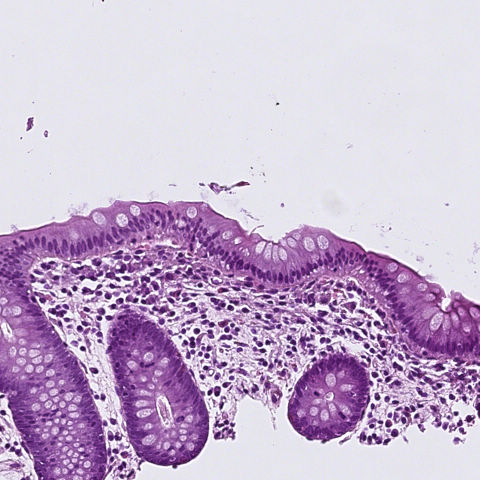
Colonic mucosa, H&E; the field is about 0.4 mm wide.
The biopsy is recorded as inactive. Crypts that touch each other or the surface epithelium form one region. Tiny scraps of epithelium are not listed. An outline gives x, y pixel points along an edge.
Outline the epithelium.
(0, 236) (0, 391) (38, 479) (104, 479) (108, 462) (90, 384) (33, 296) (30, 270) (42, 259) (82, 260) (125, 245) (171, 241) (268, 287) (354, 278) (414, 346) (479, 360) (479, 304) (453, 297) (444, 305) (438, 285) (326, 228) (305, 226) (273, 241) (202, 202) (131, 200)
(129, 310) (107, 335) (126, 430) (143, 460) (174, 468) (200, 454) (209, 436) (210, 416) (172, 340) (154, 322)
(350, 355) (331, 355) (316, 363) (295, 386) (287, 416) (295, 430) (308, 439) (340, 437) (363, 419) (371, 383) (360, 362)
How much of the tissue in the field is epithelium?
About 50%.